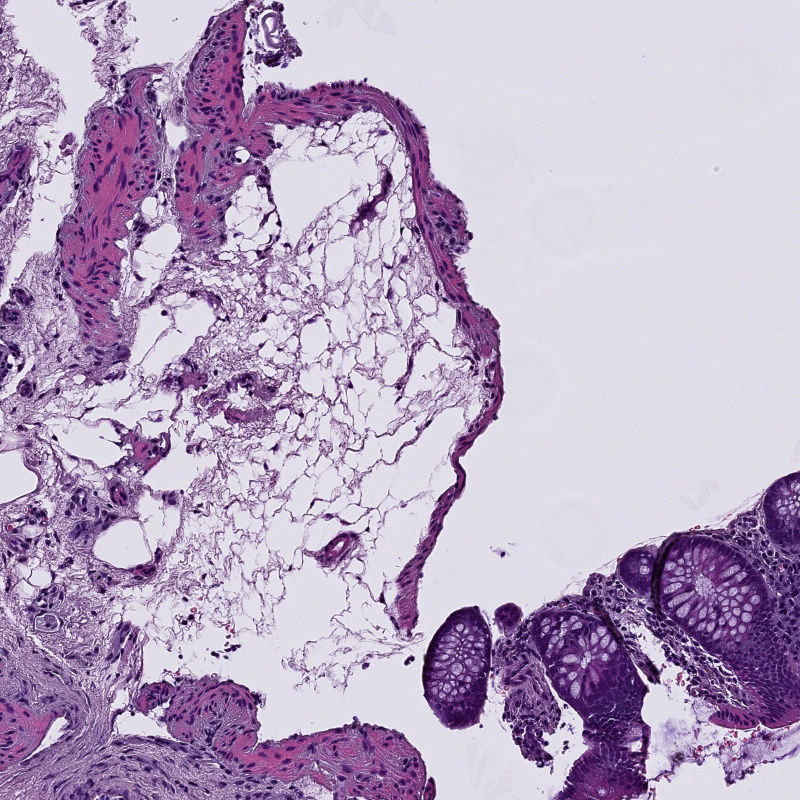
Colonic mucosa, H&E; the field is about 0.7 mm wide.
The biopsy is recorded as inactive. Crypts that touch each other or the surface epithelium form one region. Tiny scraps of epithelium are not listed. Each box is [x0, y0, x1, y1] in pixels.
Epithelium makes up about 10% of the tissue, in 5 regions, 3 cut by the border.
Epithelium:
[763, 472, 799, 550]
[422, 607, 493, 729]
[495, 603, 522, 631]
[531, 609, 651, 799]
[618, 535, 799, 731]